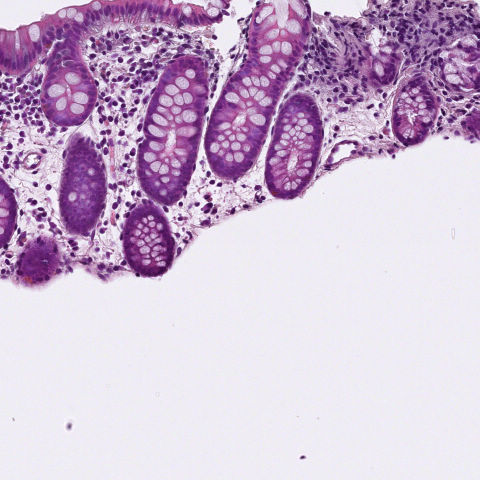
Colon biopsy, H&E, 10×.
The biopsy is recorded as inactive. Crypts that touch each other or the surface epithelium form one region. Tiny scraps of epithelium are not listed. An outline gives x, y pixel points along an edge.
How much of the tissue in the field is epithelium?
About 50%.
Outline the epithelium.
0,69 20,74 45,56 41,104 46,117 58,126 75,127 88,118 98,100 97,84 84,60 88,40 114,26 210,26 223,19 231,0 202,0 205,6 172,0 93,0 68,6 14,30 1,28
307,0 290,0 283,25 273,3 255,1 248,57 224,85 207,124 210,82 202,59 185,56 166,68 153,91 137,153 137,175 149,197 167,206 176,203 189,185 201,145 212,170 224,179 238,179 252,168 308,45 312,9
307,94 294,95 280,109 265,159 265,184 281,200 304,193 322,154 323,119
386,31 382,33 377,45 363,35 355,45 356,65 364,83 376,89 387,86 395,80 402,59 400,46
416,67 410,69 395,92 391,113 392,131 408,147 421,144 429,136 440,109 424,70
472,35 460,38 434,59 434,68 441,80 457,93 479,93 479,38
473,110 462,119 461,129 464,135 467,137 479,138 479,110
1,176 0,176 0,249 8,244 12,238 18,223 19,205 15,199 14,192 12,188
48,237 38,238 20,256 17,275 27,285 45,284 57,273 61,255 56,242
75,136 70,141 65,159 59,209 69,231 86,234 98,222 106,206 108,183 102,159 91,141
142,205 126,219 121,235 122,248 127,263 135,273 153,278 171,268 176,243 169,222 160,209